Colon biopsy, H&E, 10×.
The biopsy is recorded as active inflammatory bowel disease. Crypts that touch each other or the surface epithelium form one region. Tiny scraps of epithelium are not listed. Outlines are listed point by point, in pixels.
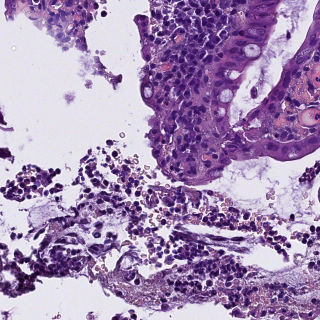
Epithelium:
(137, 13) (133, 17) (133, 22) (139, 31) (140, 56) (144, 61) (144, 64) (140, 68) (140, 95) (143, 103) (151, 108) (155, 114) (150, 127) (149, 143) (156, 164) (159, 167) (164, 167) (167, 163) (167, 159) (161, 144) (161, 130) (168, 116) (168, 112) (154, 94) (152, 88) (151, 26) (148, 18) (144, 14)
(319, 0) (306, 38) (283, 68) (279, 82) (258, 107) (234, 122) (235, 94) (243, 81) (245, 71) (263, 56) (278, 19) (278, 6) (283, 0) (250, 1) (244, 20) (233, 32) (230, 42) (224, 49) (223, 57) (213, 73) (209, 87) (210, 110) (218, 130) (218, 139) (225, 145) (224, 154) (203, 177) (192, 179) (193, 185) (201, 185) (220, 178) (225, 166) (232, 162) (257, 159) (291, 162) (300, 160) (319, 149) (319, 125) (308, 136) (299, 137) (291, 142) (275, 141) (269, 136) (277, 102) (315, 49) (319, 47)
Epithelium makes up about 15% of the tissue, in 2 regions, 1 cut by the border.